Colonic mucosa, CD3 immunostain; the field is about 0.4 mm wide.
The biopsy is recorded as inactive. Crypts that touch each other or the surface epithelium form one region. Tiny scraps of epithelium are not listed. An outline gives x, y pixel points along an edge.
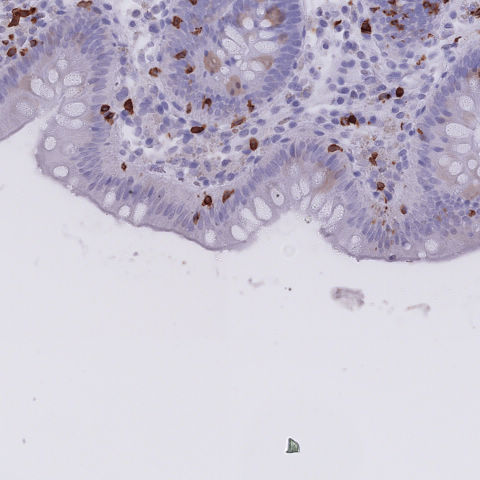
Epithelium:
(0, 72) (0, 143) (46, 116) (38, 169) (136, 229) (173, 234) (210, 253) (237, 252) (293, 212) (317, 222) (334, 250) (361, 262) (444, 263) (479, 251) (479, 41) (450, 69) (416, 125) (413, 180) (391, 209) (372, 200) (338, 143) (310, 132) (270, 149) (215, 197) (129, 168) (114, 134) (118, 39) (96, 6) (64, 15)
(158, 55) (162, 88) (179, 111) (217, 124) (252, 114) (299, 67) (304, 0) (175, 0)
(365, 1) (378, 43) (394, 56) (412, 62) (435, 29) (448, 0)
Epithelium makes up about 60% of the tissue, in 3 regions, 3 cut by the border.